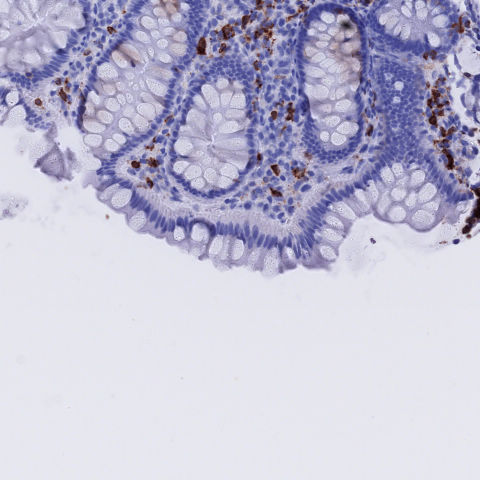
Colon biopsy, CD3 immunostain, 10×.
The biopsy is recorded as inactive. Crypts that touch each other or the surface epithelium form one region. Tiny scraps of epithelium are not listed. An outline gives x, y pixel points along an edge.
Epithelium:
(0, 0) (0, 122) (20, 111) (26, 131) (39, 131) (45, 143) (36, 168) (58, 183) (70, 182) (78, 159) (73, 150) (60, 147) (59, 121) (41, 94) (91, 30) (93, 2)
(79, 96) (73, 124) (96, 163) (85, 183) (140, 234) (228, 270) (324, 271) (356, 220) (372, 216) (426, 233) (456, 223) (472, 204) (471, 193) (443, 171) (427, 144) (424, 73) (385, 61) (375, 75) (377, 153) (355, 177) (317, 192) (291, 225) (242, 215) (209, 220) (157, 201) (125, 175) (124, 161) (171, 112) (213, 0) (135, 0)
(239, 56) (220, 56) (197, 77) (167, 141) (168, 174) (204, 202) (229, 195) (260, 163) (255, 74)
(323, 3) (305, 15) (294, 58) (303, 151) (319, 165) (331, 165) (349, 157) (363, 138) (369, 49) (358, 14) (347, 6)
(369, 14) (370, 26) (379, 41) (411, 56) (443, 59) (454, 50) (462, 34) (460, 17) (451, 0) (378, 0)
(472, 79) (471, 89) (463, 101) (464, 105) (468, 111) (468, 114) (475, 120) (479, 126) (479, 74)
Epithelium makes up about 65% of the tissue, in 6 regions, 4 cut by the border.